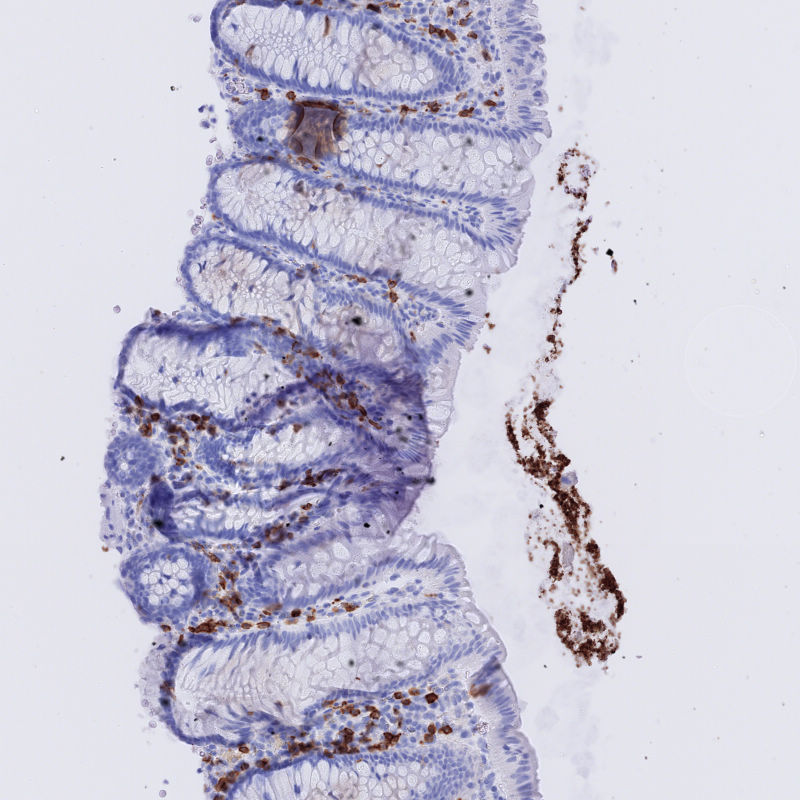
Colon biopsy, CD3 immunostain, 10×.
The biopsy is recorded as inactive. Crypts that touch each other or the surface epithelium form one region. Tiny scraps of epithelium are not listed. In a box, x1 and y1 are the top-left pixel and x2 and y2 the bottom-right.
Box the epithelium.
x1=115 y1=0 x2=550 y2=799
x1=210 y1=0 x2=470 y2=103
x1=105 y1=433 x2=162 y2=487
x1=122 y1=547 x2=211 y2=623
x1=220 y1=742 x2=478 y2=799
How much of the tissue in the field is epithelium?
About 70%.